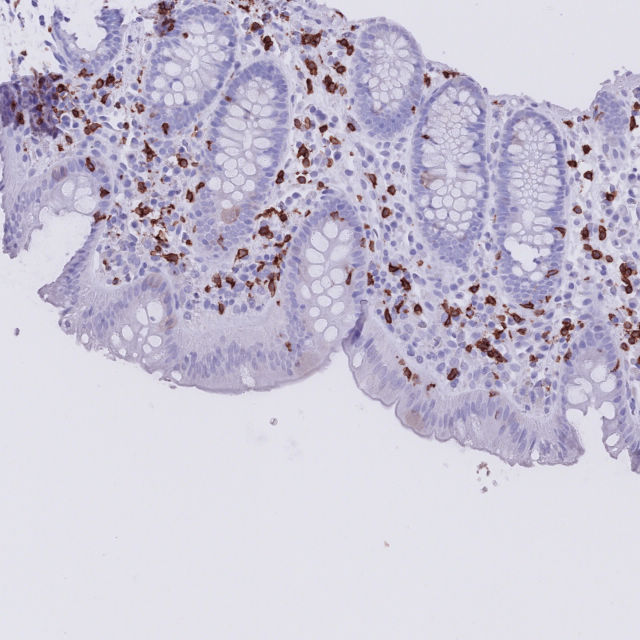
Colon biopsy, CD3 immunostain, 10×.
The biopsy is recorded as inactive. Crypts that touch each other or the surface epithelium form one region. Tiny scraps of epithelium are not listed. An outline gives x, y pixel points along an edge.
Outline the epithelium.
(121, 8) (105, 6) (95, 18) (95, 24) (104, 32) (104, 36) (93, 49) (78, 45) (77, 34) (62, 27) (63, 23) (71, 21) (70, 17) (64, 16) (59, 7) (54, 9) (50, 17) (52, 39) (58, 46) (63, 63) (74, 75) (91, 79) (119, 58) (124, 50) (128, 30) (126, 16)
(199, 3) (159, 33) (143, 78) (143, 112) (154, 134) (173, 138) (217, 104) (189, 220) (198, 251) (222, 262) (254, 234) (292, 134) (291, 85) (271, 59) (231, 78) (238, 26) (221, 7)
(376, 20) (360, 34) (351, 60) (355, 115) (382, 140) (417, 120) (409, 201) (421, 237) (439, 261) (465, 268) (493, 197) (501, 290) (522, 310) (543, 309) (562, 287) (572, 187) (557, 124) (532, 108) (517, 111) (504, 126) (492, 179) (489, 104) (479, 84) (453, 74) (425, 98) (429, 75) (419, 43) (402, 25); excluding (508, 241) (527, 245) (537, 251) (538, 256) (533, 260) (535, 263) (533, 270) (529, 271) (520, 261) (512, 256) (510, 250) (506, 246)
(604, 89) (591, 106) (592, 119) (597, 130) (609, 144) (624, 148) (627, 145) (628, 114) (616, 94) (609, 89)
(2, 200) (2, 250) (12, 259) (30, 249) (33, 234) (45, 227) (44, 213) (89, 219) (82, 244) (39, 294) (58, 310) (60, 329) (88, 352) (105, 349) (113, 359) (148, 375) (159, 374) (167, 383) (230, 396) (296, 384) (328, 367) (342, 352) (356, 386) (372, 401) (392, 408) (396, 419) (418, 437) (452, 441) (512, 467) (576, 463) (585, 448) (567, 412) (586, 416) (590, 408) (599, 411) (607, 403) (613, 416) (601, 417) (603, 446) (616, 460) (626, 451) (630, 469) (639, 475) (639, 422) (629, 404) (623, 354) (601, 303) (585, 304) (580, 332) (562, 357) (557, 408) (551, 418) (541, 420) (496, 391) (442, 395) (390, 358) (371, 311) (366, 228) (343, 193) (317, 204) (290, 242) (279, 289) (282, 321) (247, 343) (190, 342) (181, 331) (177, 295) (160, 275) (116, 289) (98, 283) (96, 249) (114, 200) (113, 177) (104, 161) (79, 152)
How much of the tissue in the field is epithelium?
About 50%.